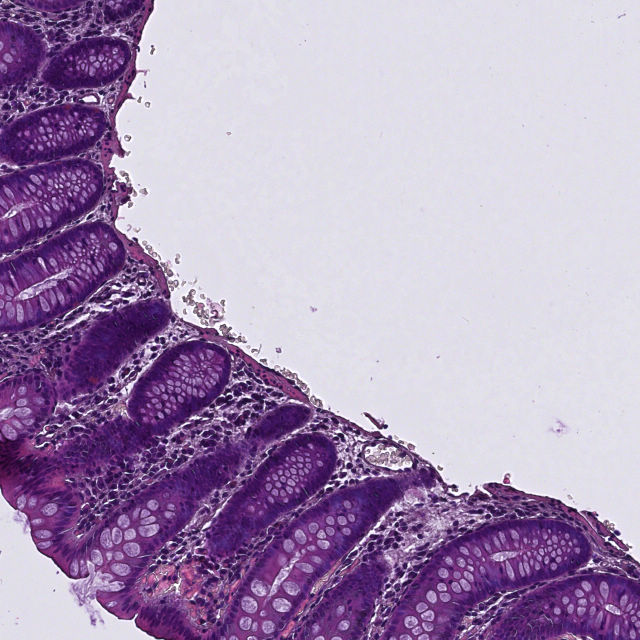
Colon biopsy, H&E, 10×.
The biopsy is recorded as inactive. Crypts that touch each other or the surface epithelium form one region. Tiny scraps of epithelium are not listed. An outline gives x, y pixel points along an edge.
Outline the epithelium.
101,109 83,104 49,107 3,131 1,160 38,165 0,177 0,254 52,233 100,202 106,190 100,167 87,159 61,159 92,148 102,138 108,120
0,20 0,88 24,81 34,74 44,60 45,46 41,38 31,29
9,0 18,5 46,13 57,13 75,8 84,0
131,49 117,37 87,39 60,52 47,67 44,78 49,85 59,90 106,86 120,78 132,65
99,8 105,19 110,22 131,20 142,11 147,0 99,0
121,234 101,220 0,262 0,334 33,329 82,304 123,268 127,249
0,383 0,488 4,497 25,516 42,554 69,578 98,580 94,595 101,605 157,639 281,639 311,591 397,502 421,495 436,481 435,471 425,468 370,479 307,510 256,559 224,616 210,629 199,630 181,598 154,590 148,579 151,564 215,489 248,457 303,426 311,418 310,409 295,403 277,408 215,452 138,493 89,534 78,537 75,524 80,502 68,478 129,457 198,414 229,383 231,357 224,348 203,339 174,346 136,384 126,416 48,451 33,449 31,442 55,400 65,401 96,388 167,326 172,314 169,305 152,298 98,320 73,353 57,389 40,373 20,374
336,446 321,434 301,434 284,444 217,518 208,539 210,550 221,557 236,552 319,491 337,466
384,556 378,552 365,556 325,596 295,639 361,639 390,571
592,545 582,530 559,519 511,518 473,529 437,550 381,639 455,639 480,603 582,567
639,583 598,572 552,583 500,618 486,639 639,639
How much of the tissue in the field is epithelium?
About 60%.